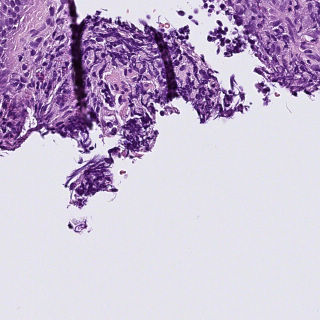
Colon biopsy, H&E, 10×.
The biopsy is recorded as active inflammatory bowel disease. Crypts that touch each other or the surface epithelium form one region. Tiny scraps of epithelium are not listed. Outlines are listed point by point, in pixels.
Epithelium:
36,0 0,0 0,104 15,64 17,39 30,20
Epithelium makes up under 5% of the tissue, in 1 region, 1 cut by the border.